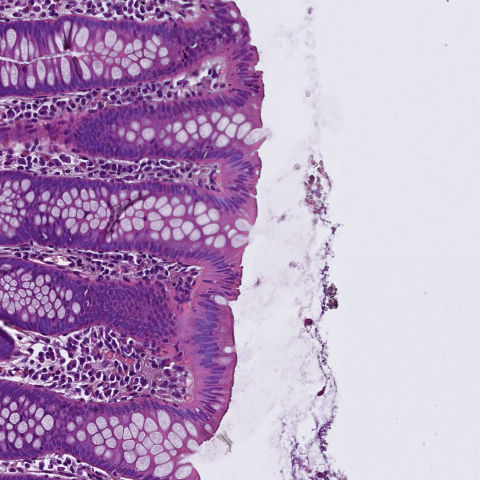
Colonic mucosa, H&E; the field is about 0.4 mm wide.
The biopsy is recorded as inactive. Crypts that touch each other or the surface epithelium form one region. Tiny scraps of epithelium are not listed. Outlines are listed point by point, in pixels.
Epithelium:
233,0 197,0 191,21 76,14 0,21 0,99 158,82 211,61 225,72 217,91 0,130 6,146 49,140 96,158 205,165 220,182 208,191 185,182 0,170 0,246 149,254 200,269 184,317 158,283 89,280 0,256 5,324 53,337 106,326 158,352 179,351 192,374 184,402 149,395 83,401 0,379 0,461 70,455 128,479 201,479 189,458 218,430 233,394 231,303 258,215 265,141 260,55
Epithelium makes up about 65% of the tissue, in 1 region, 1 cut by the border.